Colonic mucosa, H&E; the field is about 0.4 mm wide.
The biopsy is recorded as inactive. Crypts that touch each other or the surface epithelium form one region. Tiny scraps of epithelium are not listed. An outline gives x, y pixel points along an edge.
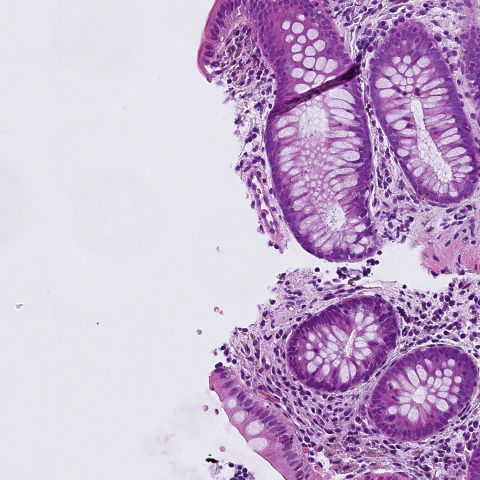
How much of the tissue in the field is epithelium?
About 50%.
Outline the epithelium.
(217, 0) (197, 65) (210, 76) (238, 25) (257, 36) (276, 80) (263, 139) (289, 229) (317, 258) (371, 257) (381, 244) (369, 200) (373, 147) (359, 70) (317, 0); excluding (308, 108) (317, 106) (325, 111) (327, 119) (327, 130) (322, 133) (315, 130) (308, 134) (303, 133) (301, 127) (301, 118)
(402, 18) (369, 63) (370, 97) (416, 193) (451, 206) (468, 199) (479, 183) (473, 130) (432, 35) (421, 23); excluding (413, 100) (418, 100) (421, 103) (424, 129) (445, 163) (450, 166) (451, 179) (446, 182) (439, 178) (437, 172) (430, 163) (430, 148) (427, 142) (420, 138) (420, 128) (411, 110) (411, 102)
(468, 22) (461, 34) (463, 72) (479, 106) (479, 25)
(218, 362) (209, 376) (211, 388) (244, 439) (264, 443) (256, 453) (284, 479) (330, 479) (300, 451) (294, 430) (282, 414) (248, 389) (232, 368)
(386, 302) (376, 296) (348, 298) (305, 321) (288, 341) (290, 370) (309, 388) (341, 393) (368, 380) (395, 347) (400, 330)
(470, 356) (454, 346) (437, 345) (397, 360) (370, 398) (369, 416) (375, 426) (402, 443) (442, 431) (475, 393) (479, 371)